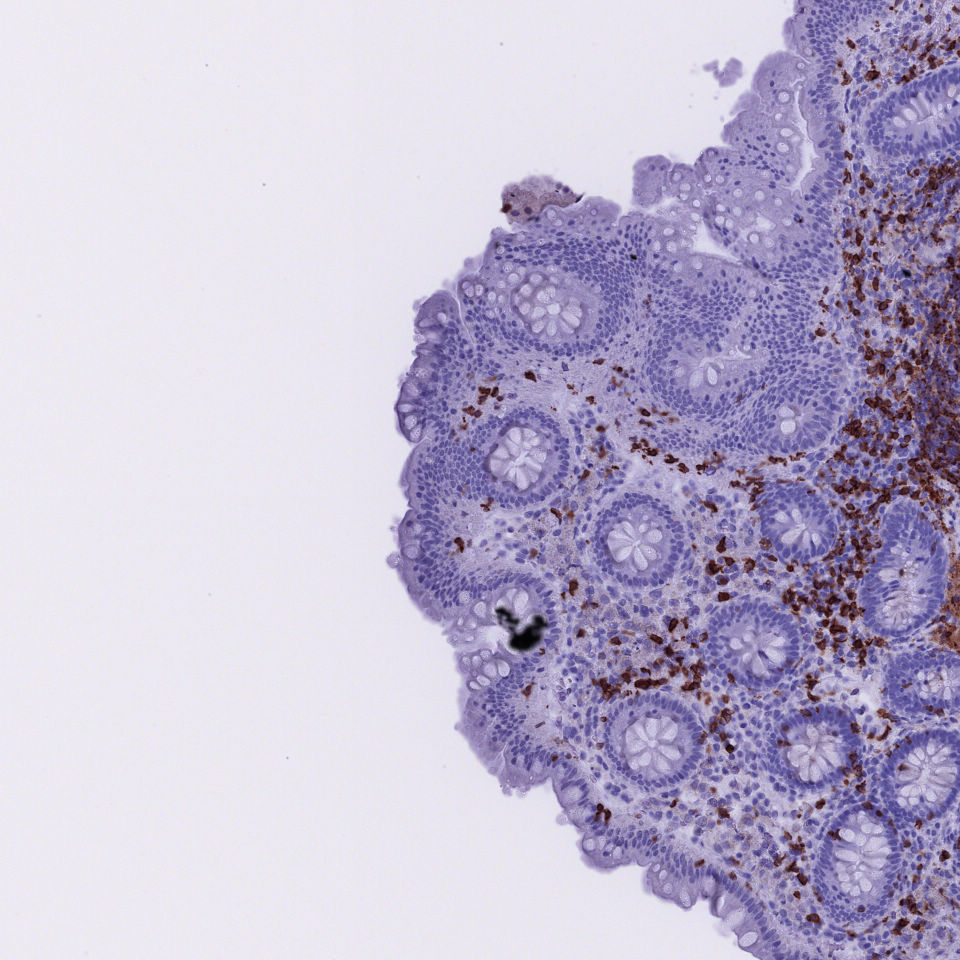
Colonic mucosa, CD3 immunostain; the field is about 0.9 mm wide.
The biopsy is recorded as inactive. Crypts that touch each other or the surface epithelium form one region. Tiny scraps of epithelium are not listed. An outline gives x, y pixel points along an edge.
Epithelium:
794,0 785,48 758,67 721,145 692,163 639,160 629,211 601,196 582,201 548,177 507,185 509,229 491,233 453,292 415,305 414,360 393,407 410,447 396,572 454,650 461,735 500,785 551,789 588,867 637,866 661,902 684,911 706,902 756,959 857,959 797,943 736,874 610,808 553,733 544,682 565,638 558,588 473,542 486,520 558,494 574,447 539,403 477,423 463,413 475,390 506,376 516,352 568,367 606,355 630,361 654,408 678,420 642,433 671,463 708,474 828,442 849,382 825,308 841,271 837,203 850,178 845,70 854,41 888,21 899,0
959,66 904,86 868,112 864,135 873,156 897,161 959,143
633,484 614,496 593,527 591,553 613,583 644,590 674,576 687,553 689,539 683,519 669,500
765,485 755,501 758,529 765,543 796,563 828,553 837,540 838,526 827,500 795,480 780,478
910,502 894,506 884,518 882,546 859,593 864,623 885,638 900,638 921,629 946,599 948,556 943,539 927,514
724,605 703,624 704,645 715,669 754,691 775,687 798,661 801,623 764,599
640,689 606,712 602,745 626,782 643,792 681,784 696,770 705,734 687,704 656,689
835,705 800,709 782,720 762,749 765,768 812,793 846,780 861,759 862,739 853,717
952,731 918,732 888,753 879,775 881,795 904,822 922,826 936,821 959,797 959,736
886,666 881,695 895,709 906,714 959,710 959,657 942,652 904,653
869,802 850,807 833,820 813,869 813,895 839,925 869,924 894,905 903,884 905,862 898,831 885,812
Epithelium makes up about 55% of the tissue, in 11 regions, 4 cut by the border.